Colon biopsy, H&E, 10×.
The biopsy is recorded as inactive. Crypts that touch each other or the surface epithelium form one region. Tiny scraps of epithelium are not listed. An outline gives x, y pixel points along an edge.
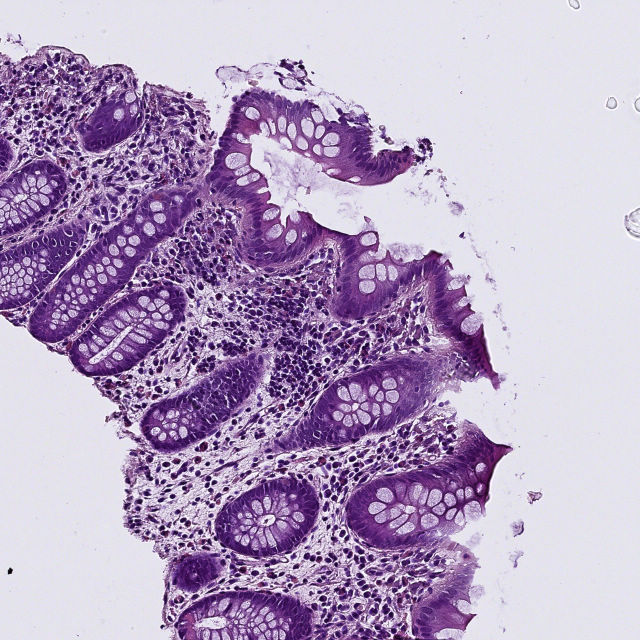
Epithelium:
29,321 33,336 49,344 74,334 122,289 136,268 174,234 203,199 212,198 242,213 240,250 252,265 279,267 333,243 342,260 333,302 338,318 362,318 414,289 424,288 434,324 450,344 438,356 404,355 339,379 306,418 275,440 273,452 340,447 385,433 416,416 445,380 485,378 496,389 501,382 491,363 484,328 473,324 474,311 465,287 457,284 450,272 451,264 438,252 412,261 389,252 381,256 381,243 373,230 342,232 322,225 303,211 282,220 281,208 271,201 265,175 251,164 251,136 265,133 275,141 286,140 295,152 320,164 333,178 371,187 406,172 414,160 412,149 375,152 373,135 364,124 352,125 345,117 330,120 319,105 308,99 292,100 261,88 250,89 234,103 203,184 151,193 61,276
134,86 104,99 80,131 88,151 102,153 129,138 139,128 146,104
85,225 61,225 0,254 0,311 21,307 50,284 84,242
57,165 48,160 33,162 0,186 0,239 28,229 61,202 68,186
182,290 170,282 157,282 110,307 70,346 76,369 92,379 129,371 184,319 187,300
263,358 253,353 226,363 190,389 154,404 141,421 145,439 168,454 208,437 255,392 266,371
315,490 294,477 262,482 222,509 215,521 217,537 227,548 256,559 290,552 317,520
478,429 470,430 443,460 369,482 346,506 351,529 377,548 446,549 458,555 436,592 415,610 412,636 394,639 454,639 449,633 464,630 473,618 462,605 471,600 478,564 446,532 456,530 458,517 468,508 485,508 495,468 509,450
213,556 205,553 185,555 176,564 173,582 189,592 198,591 209,585 218,577 221,569
314,618 292,597 246,589 195,602 180,615 181,639 307,639
Epithelium makes up about 45% of the tissue, in 10 regions, 4 cut by the border.